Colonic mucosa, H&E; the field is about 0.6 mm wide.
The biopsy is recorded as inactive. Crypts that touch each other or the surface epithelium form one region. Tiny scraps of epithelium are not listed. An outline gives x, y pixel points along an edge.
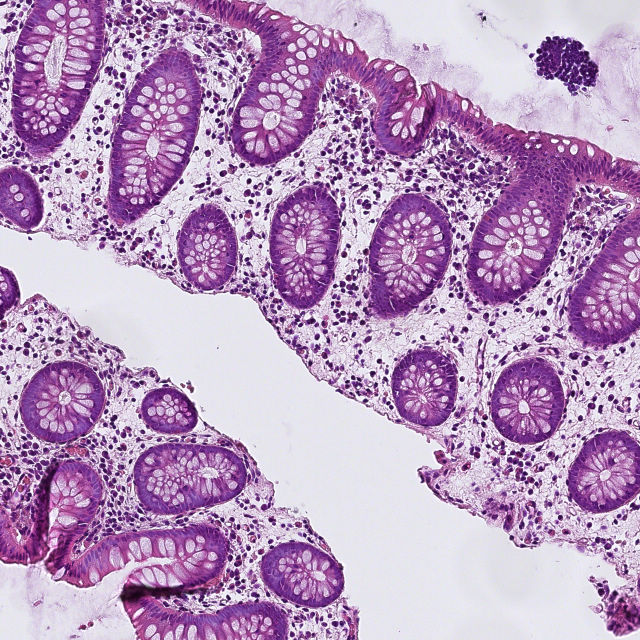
Epithelium:
(105, 0) (36, 0) (14, 49) (12, 117) (37, 155) (60, 146) (89, 100) (104, 55)
(175, 47) (163, 51) (138, 78) (114, 131) (108, 212) (121, 225) (161, 203) (195, 145) (204, 93) (190, 55)
(181, 0) (260, 39) (260, 58) (233, 112) (230, 131) (239, 155) (254, 165) (276, 164) (304, 143) (312, 132) (325, 84) (333, 76) (356, 81) (375, 98) (374, 132) (390, 153) (412, 153) (436, 124) (448, 124) (507, 161) (516, 180) (482, 217) (468, 255) (471, 290) (484, 302) (510, 302) (540, 283) (557, 254) (579, 185) (600, 184) (630, 195) (635, 209) (569, 300) (568, 318) (573, 333) (590, 347) (614, 345) (639, 331) (639, 163) (614, 157) (587, 140) (494, 123) (454, 90) (434, 82) (418, 84) (408, 69) (390, 59) (370, 59) (350, 38) (327, 34) (265, 3)
(0, 171) (0, 212) (23, 229) (35, 227) (44, 215) (44, 201) (37, 184) (17, 168)
(204, 205) (182, 225) (177, 237) (177, 257) (187, 280) (199, 289) (211, 291) (231, 279) (238, 264) (239, 243) (224, 211) (214, 205)
(322, 187) (309, 186) (287, 197) (277, 207) (270, 227) (274, 284) (283, 299) (296, 309) (318, 304) (336, 275) (342, 217) (334, 198)
(420, 194) (390, 204) (369, 246) (369, 304) (385, 320) (408, 315) (426, 300) (451, 260) (454, 237) (446, 215)
(0, 265) (0, 321) (18, 302) (21, 294) (15, 275)
(78, 361) (51, 363) (33, 377) (22, 394) (21, 417) (44, 441) (72, 441) (86, 435) (101, 417) (106, 403) (103, 385) (91, 368)
(426, 347) (409, 352) (397, 365) (391, 377) (391, 388) (401, 416) (428, 429) (442, 425) (450, 417) (456, 405) (459, 379) (457, 368) (449, 357)
(525, 358) (501, 374) (490, 396) (490, 415) (503, 436) (533, 445) (559, 429) (566, 400) (550, 364) (540, 358)
(0, 509) (0, 559) (8, 564) (42, 564) (55, 579) (88, 588) (131, 560) (136, 563) (120, 596) (136, 639) (287, 637) (287, 618) (270, 602) (239, 602) (195, 614) (167, 608) (159, 601) (212, 584) (221, 576) (230, 546) (218, 529) (206, 523) (112, 535) (76, 556) (75, 545) (93, 522) (105, 489) (100, 476) (85, 463) (63, 461) (47, 471) (36, 493) (30, 533) (19, 535)
(133, 468) (140, 503) (159, 516) (224, 504) (242, 492) (248, 472) (242, 459) (227, 448) (183, 442) (153, 446)
(143, 400) (141, 416) (148, 427) (158, 433) (175, 436) (189, 432) (198, 423) (199, 415) (193, 402) (173, 387) (151, 391)
(623, 431) (598, 434) (583, 446) (571, 465) (569, 498) (585, 511) (605, 514) (639, 493) (639, 444)
(262, 559) (261, 577) (265, 584) (296, 605) (320, 609) (334, 603) (344, 589) (341, 565) (311, 544) (284, 542) (273, 547)
Epithelium makes up about 45% of the tissue, in 16 regions, 6 cut by the border.